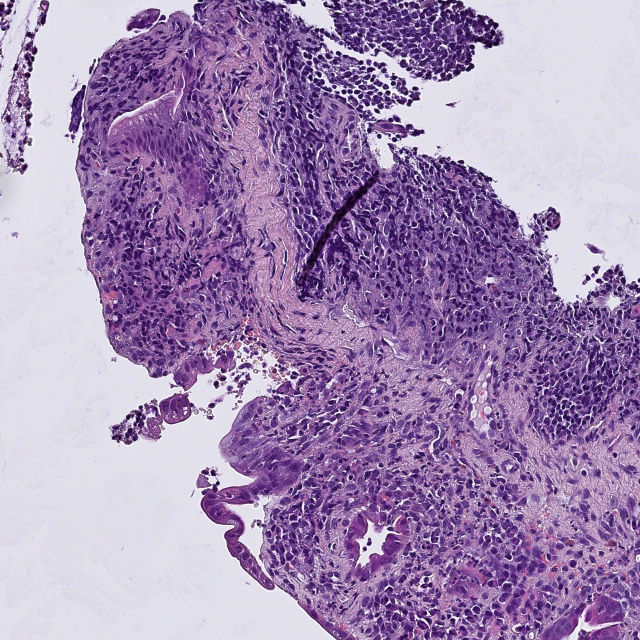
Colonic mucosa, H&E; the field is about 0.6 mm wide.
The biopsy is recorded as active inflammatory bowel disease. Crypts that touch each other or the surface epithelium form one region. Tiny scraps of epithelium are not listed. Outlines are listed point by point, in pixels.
Epithelium:
(190, 64) (184, 69) (178, 98) (160, 101) (121, 120) (108, 134) (106, 155) (117, 161) (135, 156) (154, 159) (172, 173) (190, 199) (198, 201) (209, 192) (216, 153) (203, 73) (198, 65)
(161, 11) (156, 8) (149, 8) (141, 11) (131, 17) (127, 29) (131, 31) (145, 30) (150, 28) (159, 18)
(231, 352) (226, 351) (216, 358) (201, 354) (191, 357) (174, 374) (174, 381) (183, 392) (177, 393) (157, 405) (147, 404) (144, 407) (146, 412) (154, 413) (154, 416) (147, 422) (147, 429) (155, 438) (158, 439) (160, 437) (161, 425) (163, 423) (173, 425) (183, 422) (191, 416) (192, 408) (187, 392) (197, 382) (199, 375) (209, 374) (215, 369) (222, 370) (231, 367) (234, 360)
(257, 398) (242, 409) (220, 445) (221, 453) (230, 465) (251, 481) (241, 486) (206, 489) (202, 508) (213, 522) (228, 527) (224, 537) (231, 555) (254, 580) (272, 590) (275, 584) (240, 540) (246, 527) (230, 506) (246, 505) (262, 497) (282, 493) (297, 481) (301, 467) (280, 447) (264, 438) (253, 424) (255, 411) (264, 404)
(394, 505) (378, 503) (365, 508) (347, 532) (345, 558) (351, 574) (358, 579) (370, 579) (390, 565) (407, 540) (409, 517); excluding (371, 522) (373, 529) (377, 533) (380, 533) (384, 528) (388, 532) (381, 546) (382, 552) (380, 554) (372, 553) (368, 557) (368, 562) (362, 565) (359, 562) (361, 554) (359, 541) (364, 538) (368, 531) (369, 523)
(298, 602) (298, 605) (309, 617) (334, 639) (358, 639) (316, 611) (307, 601) (300, 600)
(625, 615) (618, 602) (602, 596) (588, 609) (579, 607) (572, 610) (537, 639) (567, 639) (578, 626) (580, 618) (592, 630) (583, 630) (578, 639) (620, 639)
Epithelium makes up about 10% of the tissue, in 7 regions, 2 cut by the border.